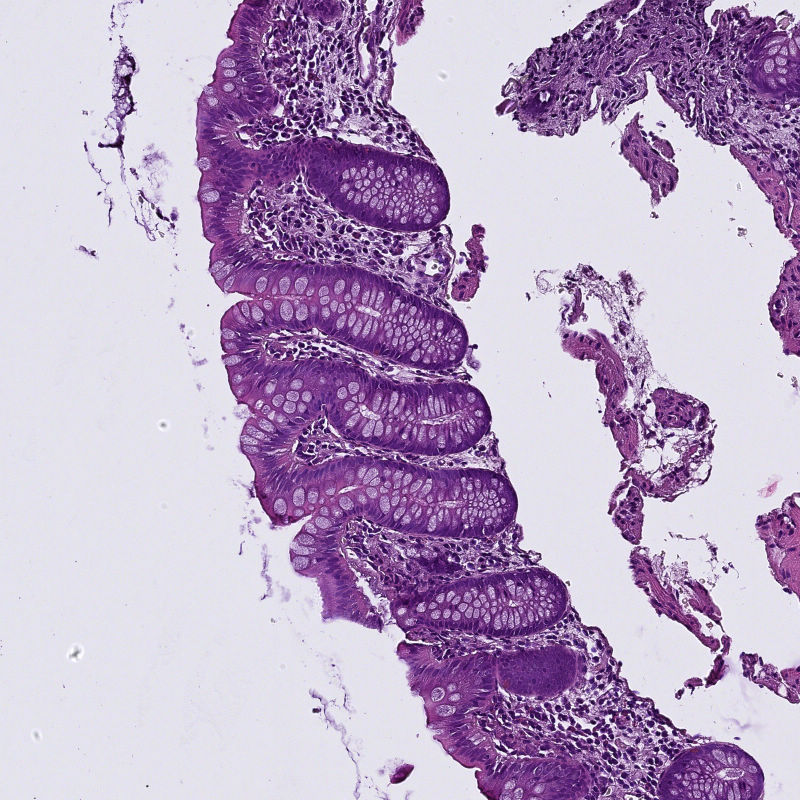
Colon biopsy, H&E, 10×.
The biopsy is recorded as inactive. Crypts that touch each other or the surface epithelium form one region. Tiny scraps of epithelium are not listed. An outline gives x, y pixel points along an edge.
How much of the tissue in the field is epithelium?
About 40%.
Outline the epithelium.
(245, 0) (196, 117) (197, 201) (211, 244) (209, 271) (220, 288) (244, 297) (220, 322) (228, 382) (249, 411) (239, 446) (272, 522) (303, 523) (290, 561) (316, 582) (326, 615) (373, 629) (382, 619) (342, 554) (348, 522) (368, 518) (407, 535) (478, 539) (510, 527) (519, 500) (507, 477) (489, 469) (429, 469) (369, 455) (318, 465) (295, 458) (296, 437) (318, 416) (352, 442) (430, 457) (473, 447) (493, 418) (484, 395) (468, 383) (398, 383) (342, 361) (272, 360) (264, 350) (273, 333) (320, 330) (375, 357) (439, 372) (462, 362) (470, 340) (458, 317) (351, 264) (276, 260) (243, 231) (251, 187) (297, 177) (347, 215) (400, 233) (435, 228) (451, 207) (441, 169) (419, 157) (329, 139) (260, 149) (242, 143) (237, 129) (279, 102) (260, 55) (281, 11) (275, 0)
(294, 0) (302, 11) (321, 20) (333, 19) (344, 10) (336, 0)
(799, 23) (790, 30) (767, 29) (754, 43) (747, 59) (747, 76) (760, 93) (782, 101) (799, 99)
(398, 597) (390, 611) (405, 634) (397, 654) (407, 666) (409, 684) (424, 702) (436, 739) (453, 759) (474, 771) (481, 792) (488, 799) (580, 799) (590, 783) (581, 764) (566, 758) (504, 756) (479, 725) (479, 715) (498, 679) (514, 694) (551, 697) (576, 679) (580, 663) (575, 653) (553, 645) (438, 661) (424, 643) (426, 631) (511, 639) (549, 629) (567, 609) (569, 594) (562, 581) (543, 568) (439, 583)
(765, 775) (753, 756) (740, 747) (711, 742) (683, 752) (662, 776) (659, 799) (760, 799)